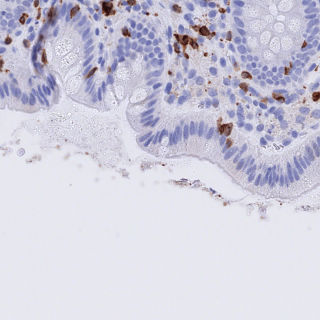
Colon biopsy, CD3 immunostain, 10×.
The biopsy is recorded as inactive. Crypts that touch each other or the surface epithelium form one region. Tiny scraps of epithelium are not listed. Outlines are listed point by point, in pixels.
Epithelium:
0,62 1,110 49,112 62,92 98,111 127,99 124,113 136,144 157,159 207,161 252,195 282,202 319,186 319,132 288,153 267,155 220,117 165,112 168,51 158,19 130,16 104,60 84,8 63,1 42,15 28,67 14,70
0,37 12,34 15,30 27,24 31,20 31,14 37,4 37,0 0,0
233,0 233,42 246,75 262,89 302,83 319,60 317,0
Epithelium makes up about 60% of the tissue, in 3 regions, 3 cut by the border.